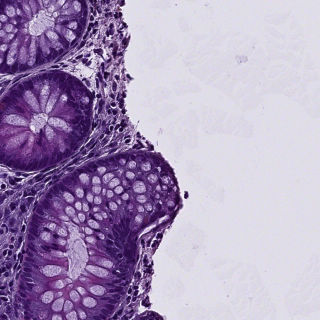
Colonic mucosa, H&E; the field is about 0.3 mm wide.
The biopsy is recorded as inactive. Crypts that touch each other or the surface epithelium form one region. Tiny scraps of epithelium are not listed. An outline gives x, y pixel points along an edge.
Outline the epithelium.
(80, 80) (60, 70) (39, 73) (0, 101) (1, 164) (36, 171) (73, 155) (90, 133) (93, 94)
(0, 73) (33, 70) (74, 50) (89, 18) (87, 1) (0, 0)
(165, 159) (119, 152) (76, 169) (44, 195) (30, 218) (14, 308) (22, 319) (108, 319) (135, 270) (140, 235) (162, 218) (173, 219) (183, 201)
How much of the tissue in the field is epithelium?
About 65%.